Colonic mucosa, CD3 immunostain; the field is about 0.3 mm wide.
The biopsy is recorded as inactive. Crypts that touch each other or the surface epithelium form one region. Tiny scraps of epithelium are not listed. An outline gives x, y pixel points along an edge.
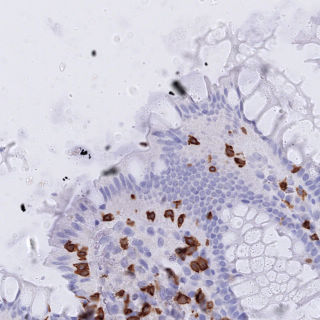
Epithelium makes up about 65% of the tissue, in 2 regions, 2 cut by the border.
Epithelium:
(277, 13) (263, 28) (256, 23) (258, 16) (252, 17) (243, 38) (231, 45) (225, 72) (215, 82) (193, 68) (172, 82) (165, 99) (178, 123) (173, 126) (153, 112) (163, 98) (151, 96) (134, 126) (144, 139) (112, 149) (111, 165) (96, 179) (79, 177) (52, 194) (54, 204) (44, 205) (43, 212) (53, 221) (47, 234) (51, 249) (43, 264) (67, 281) (79, 301) (77, 313) (69, 315) (67, 306) (55, 312) (48, 301) (41, 314) (34, 314) (36, 296) (42, 291) (49, 298) (53, 289) (1, 269) (0, 319) (92, 319) (97, 292) (86, 258) (88, 241) (116, 212) (144, 211) (152, 219) (161, 213) (197, 231) (214, 265) (216, 295) (231, 319) (285, 319) (289, 301) (295, 304) (297, 319) (319, 319) (308, 319) (301, 309) (314, 299) (319, 307) (319, 241) (244, 166) (232, 162) (227, 151) (232, 141) (253, 135) (319, 208) (316, 150) (306, 153) (307, 139) (300, 141) (298, 133) (283, 139) (296, 124) (285, 122) (288, 113) (319, 129) (314, 104) (301, 90) (301, 81) (294, 83) (258, 55) (275, 39); excluding (270, 226) (274, 227) (279, 237) (286, 236) (289, 239) (290, 245) (287, 249) (291, 254) (290, 257) (279, 256) (277, 252) (274, 254) (266, 253) (267, 247) (274, 247) (276, 242) (275, 240) (272, 240) (267, 243) (263, 240) (265, 231)
(319, 12) (313, 14) (309, 18) (308, 23) (310, 25) (310, 29) (308, 31) (300, 29) (298, 34) (292, 38) (291, 43) (295, 44) (297, 49) (301, 49) (304, 45) (313, 43) (319, 46) (319, 38) (317, 36) (317, 27) (319, 26)